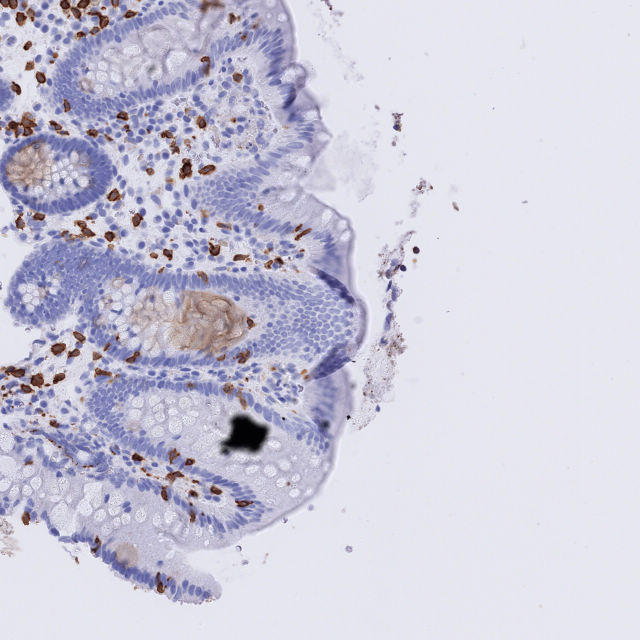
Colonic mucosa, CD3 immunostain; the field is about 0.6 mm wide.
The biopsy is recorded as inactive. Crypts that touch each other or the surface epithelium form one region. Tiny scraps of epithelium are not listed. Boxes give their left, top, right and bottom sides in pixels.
Epithelium:
left=0, top=79, right=16, bottom=111
left=0, top=0, right=368, bottom=605
left=0, top=134, right=116, bottom=216
Epithelium makes up about 65% of the tissue, in 3 regions, 3 cut by the border.